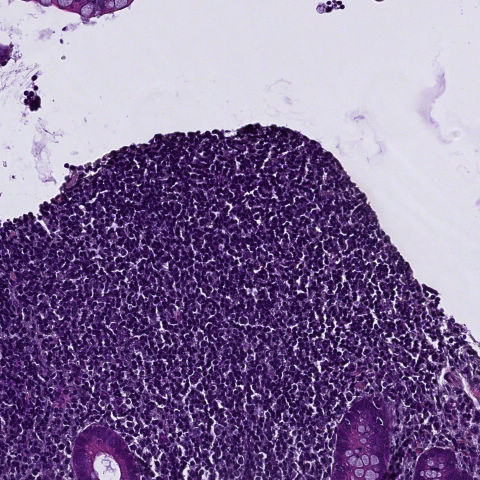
Colonic mucosa, H&E; the field is about 0.4 mm wide.
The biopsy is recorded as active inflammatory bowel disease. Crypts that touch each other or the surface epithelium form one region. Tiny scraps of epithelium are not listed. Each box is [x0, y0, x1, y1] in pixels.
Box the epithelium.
[7, 0, 135, 20]
[73, 425, 141, 479]
[331, 397, 393, 479]
[413, 448, 472, 479]
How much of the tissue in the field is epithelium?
About 5%.